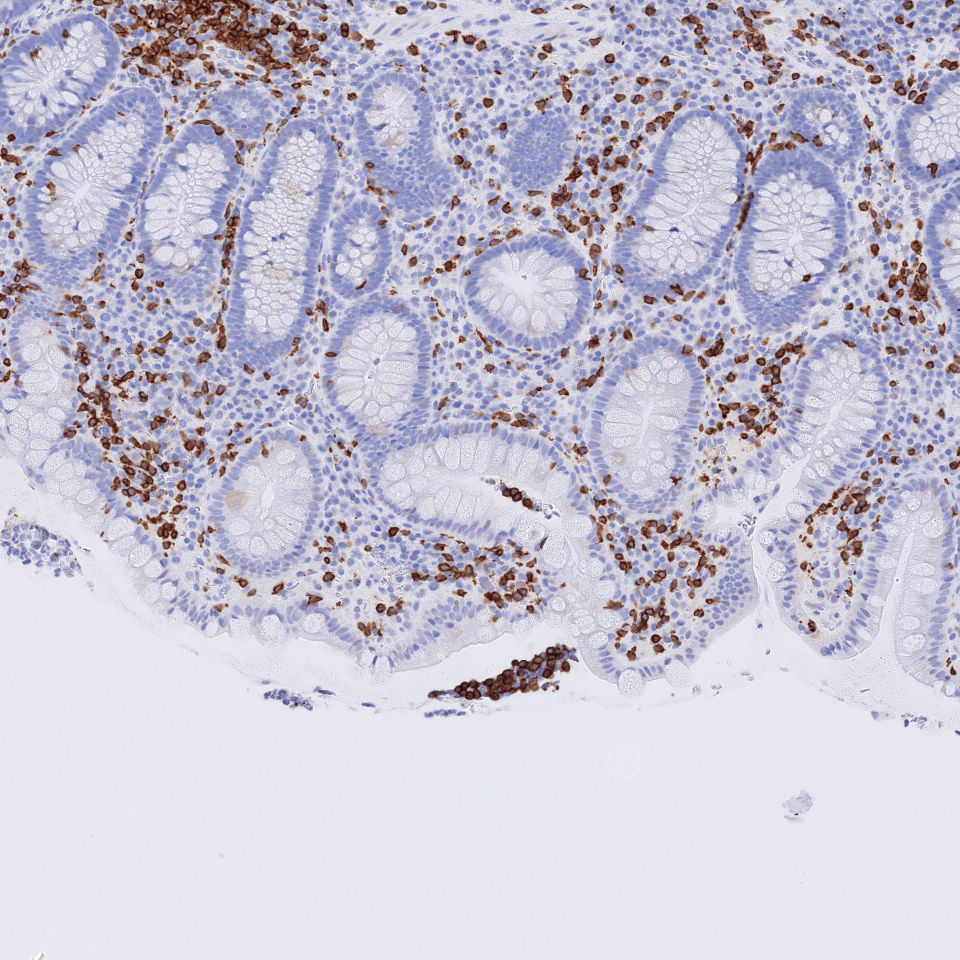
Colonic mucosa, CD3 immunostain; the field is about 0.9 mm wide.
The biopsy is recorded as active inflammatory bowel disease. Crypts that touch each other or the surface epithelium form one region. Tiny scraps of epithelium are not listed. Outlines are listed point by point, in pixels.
Epithelium:
33,174 21,203 22,237 41,288 23,301 7,332 12,368 0,392 0,457 17,459 31,489 58,494 62,504 71,500 85,521 96,515 95,533 110,549 118,544 114,550 137,574 138,594 158,586 158,597 149,604 161,605 159,613 168,619 178,611 184,623 205,635 213,621 216,635 231,635 230,622 241,616 263,644 277,639 262,625 265,617 275,616 275,629 283,629 281,643 299,636 322,641 354,657 363,669 367,650 373,655 367,666 378,679 380,658 386,658 390,674 442,660 439,652 448,657 513,633 521,620 531,627 554,614 577,626 577,647 600,678 630,688 634,676 619,682 625,671 637,673 642,686 669,681 669,665 677,661 688,668 759,602 751,546 757,517 745,511 744,519 727,524 723,533 719,523 712,524 716,505 734,506 737,494 747,498 760,474 764,489 751,499 762,513 780,490 777,479 785,469 780,456 794,463 809,454 795,486 805,500 790,503 803,512 796,516 786,509 758,532 772,559 768,571 779,576 769,581 780,617 794,631 805,632 803,533 865,462 888,415 890,379 880,350 865,336 844,330 823,336 799,365 779,429 727,477 691,496 688,532 717,566 693,635 677,651 625,663 621,649 633,612 586,486 564,455 533,433 495,421 431,421 434,337 406,300 383,289 394,261 390,220 369,200 352,203 335,220 328,259 332,289 351,304 326,343 320,386 360,456 365,482 383,507 408,523 529,559 537,581 535,597 518,607 470,595 439,598 422,611 409,635 377,646 316,594 286,604 259,597 203,600 174,571 147,522 124,498 110,457 80,433 86,391 77,337 61,299 79,290 87,274 117,248 136,206 139,260 152,283 186,307 210,299 226,215 244,166 233,138 260,139 274,118 272,100 241,83 218,92 210,108 219,123 189,125 142,195 164,138 166,111 152,90 124,89 53,148; excluding 437,479 446,474 463,475 474,472 476,461 483,457 482,453 485,451 487,452 486,467 482,472 484,476 496,477 502,481 513,480 516,484 530,486 543,494 546,491 548,481 551,478 561,480 556,476 557,474 561,474 567,478 564,480 565,492 557,497 553,497 550,502 555,508 554,514 562,519 564,529 568,533 556,547 551,546 548,543 549,540 553,539 550,535 551,530 543,524 532,520 526,520 523,523 522,514 516,516 506,529 497,527 498,519 503,517 505,512 500,511 490,502 486,508 482,508 484,511 482,514 476,513 477,499 475,498 469,501 472,512 468,512 467,516 461,518 458,510 459,505 462,503 463,498 469,495 463,490 460,491 459,498 454,498 458,500 453,509 454,511 452,513 445,513 444,509 450,507 448,503 449,497 455,491 446,479 445,483 442,482 434,490 433,488; excluding 844,383 848,386 847,400 842,406 841,411 836,421 832,425 834,427 834,429 833,430 829,429 827,433 820,438 821,442 818,444 816,442 817,435 827,424 825,421 822,420 825,419 828,416 830,412 830,409 833,405 831,402 828,401 828,396 832,392 834,388 840,387
101,18 67,16 8,51 0,63 0,133 25,148 55,135 114,78 121,49
0,27 14,24 18,18 27,14 44,0 0,0
312,118 296,119 276,134 242,204 225,351 247,374 297,349 315,316 341,170 335,137
387,71 359,95 355,146 370,185 397,210 419,220 446,202 458,179 438,149 435,107 428,91 403,71
564,114 551,111 537,114 508,142 504,169 519,193 528,197 537,195 562,175 574,141 572,122
858,107 831,90 801,90 787,109 792,139 772,146 752,173 729,118 708,108 678,116 615,229 611,267 621,286 647,301 681,298 712,275 738,231 734,285 746,319 765,333 800,323 848,253 849,207 836,169 863,152
959,70 940,78 907,105 896,122 896,160 920,182 930,183 959,171
480,252 463,274 463,291 486,331 537,352 563,346 581,332 593,288 586,259 570,241 529,233; excluding 504,255 508,255 511,261 513,257 516,257 520,269 524,268 530,261 537,263 538,272 545,278 558,268 572,269 573,275 563,279 565,297 555,304 553,313 545,314 545,320 541,325 532,318 533,312 531,310 527,310 525,316 519,320 513,318 516,308 521,305 520,302 516,301 511,306 506,305 508,296 502,293 501,285 494,281 494,274 491,271 492,268 503,269 502,257
945,192 931,207 925,222 923,242 929,275 947,310 952,326 951,338 959,352 959,273 950,277 942,275 944,270 959,269 959,184
661,334 641,336 621,353 589,402 588,461 608,492 641,516 663,514 688,491 708,382 696,354; excluding 642,369 649,373 650,379 648,381 650,384 656,386 656,415 672,418 677,421 677,424 673,428 664,428 662,423 658,426 651,423 649,424 643,436 643,446 638,448 638,436 634,433 627,436 619,429 614,432 612,428 615,427 616,424 621,424 621,419 627,412 631,414 638,414 640,412 638,402 645,395 640,389 640,385 645,382 640,374
291,428 262,434 211,494 208,525 220,557 249,578 288,575 317,535 325,472 312,443
915,477 886,498 871,529 852,607 838,629 818,637 815,645 822,657 847,659 871,644 858,631 863,629 873,638 878,633 883,606 873,605 870,599 886,600 897,568 882,567 880,559 898,562 910,521 915,520 921,527 914,534 892,623 894,654 910,676 931,688 941,682 939,691 959,701 959,664 948,646 958,565 957,512 939,479
Epithelium makes up about 50% of the tissue, in 13 regions, 6 cut by the border.